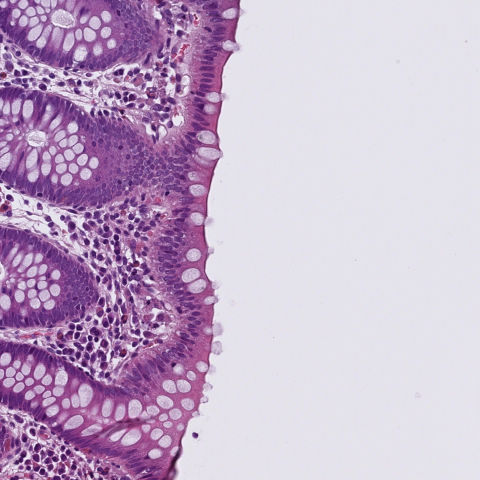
Colon biopsy, H&E, 10×.
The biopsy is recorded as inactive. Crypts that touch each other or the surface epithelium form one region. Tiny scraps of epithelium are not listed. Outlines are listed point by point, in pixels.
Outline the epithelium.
(241, 0) (172, 0) (187, 4) (198, 23) (184, 121) (163, 135) (87, 112) (56, 93) (0, 89) (1, 181) (63, 208) (100, 207) (137, 189) (166, 208) (150, 278) (173, 320) (166, 339) (105, 384) (61, 356) (0, 339) (0, 404) (83, 453) (118, 462) (134, 479) (175, 479) (210, 368) (217, 299) (206, 271) (208, 200) (223, 154) (224, 68) (237, 47)
(0, 0) (1, 30) (31, 58) (59, 69) (100, 72) (152, 55) (163, 38) (152, 10) (132, 0)
(0, 224) (0, 328) (52, 327) (93, 310) (100, 292) (88, 267) (31, 231)
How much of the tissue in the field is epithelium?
About 65%.